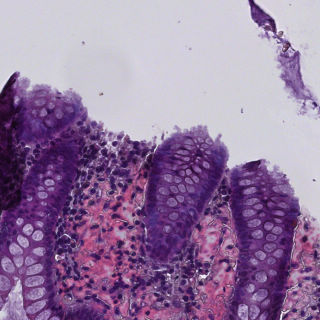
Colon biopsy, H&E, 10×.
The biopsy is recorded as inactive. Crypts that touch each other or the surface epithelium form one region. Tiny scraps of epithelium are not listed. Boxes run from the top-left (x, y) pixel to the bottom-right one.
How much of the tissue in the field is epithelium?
About 45%.
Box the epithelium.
(10, 84) to (81, 142)
(0, 138) to (117, 319)
(143, 130) to (227, 262)
(215, 161) to (300, 319)